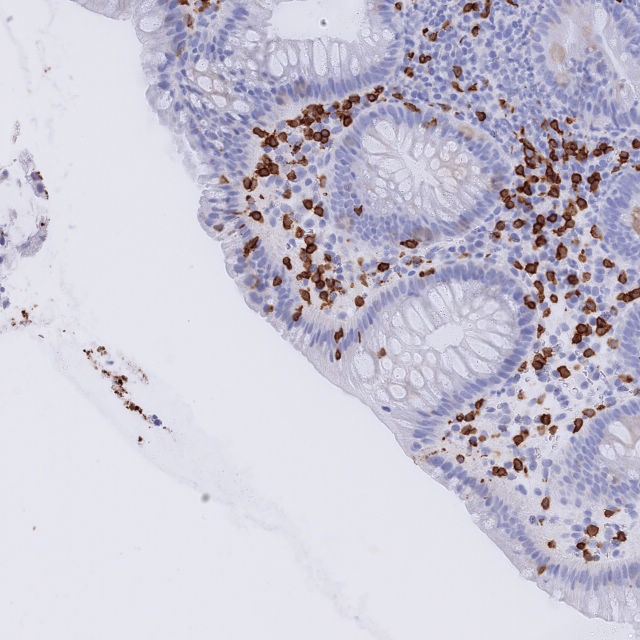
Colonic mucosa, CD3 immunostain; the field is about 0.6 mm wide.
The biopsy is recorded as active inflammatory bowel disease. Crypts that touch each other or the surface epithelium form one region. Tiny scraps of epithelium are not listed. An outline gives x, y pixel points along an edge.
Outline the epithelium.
68,0 113,20 132,18 148,58 145,97 176,144 189,145 184,161 201,189 197,220 220,243 248,308 368,406 414,463 465,502 525,580 588,618 630,624 639,639 639,556 585,563 559,554 514,492 450,457 443,443 454,418 528,358 539,323 524,285 497,266 453,262 388,285 351,316 313,309 246,208 268,128 294,108 388,81 404,47 401,0 364,0 369,34 353,41 268,36 273,6 307,0 229,0 212,31 196,25 186,0; excluding 462,328 464,336 458,345 448,345 441,351 436,350 427,340 428,335 448,324 457,325
363,115 333,152 329,205 337,229 370,250 457,237 511,182 497,146 443,111 388,104; excluding 379,125 385,123 393,129 397,136 410,137 408,154 412,158 415,156 418,145 432,148 434,152 431,160 438,163 439,170 447,171 454,182 447,186 440,177 437,177 436,183 429,186 430,191 428,193 423,185 410,195 403,192 400,184 391,174 383,175 380,165 372,162 374,158 387,160 392,155 392,145 383,139 378,129
548,0 531,50 553,95 595,124 639,126 639,24 614,0
639,164 618,181 602,208 605,240 632,263 639,263
639,302 628,312 623,319 623,323 618,330 617,337 613,343 613,348 621,359 625,368 630,370 639,378
639,399 602,412 569,440 558,459 543,461 543,482 562,506 621,507 639,501
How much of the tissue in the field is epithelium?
About 55%.